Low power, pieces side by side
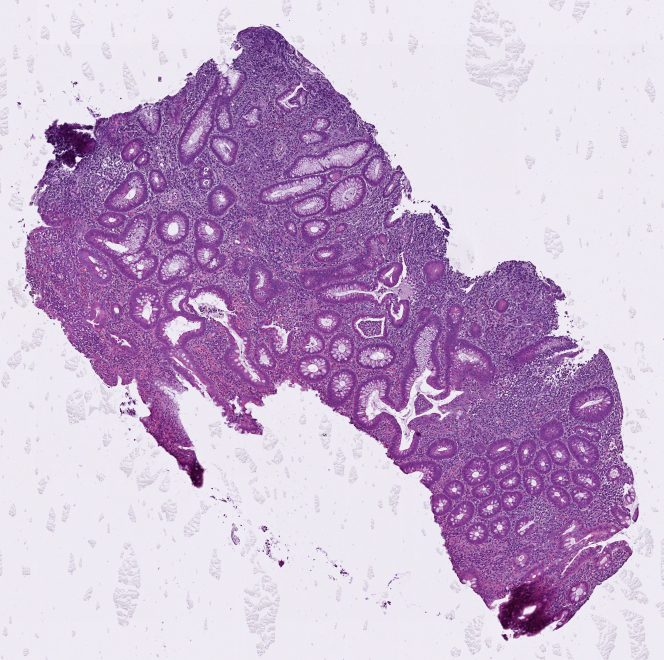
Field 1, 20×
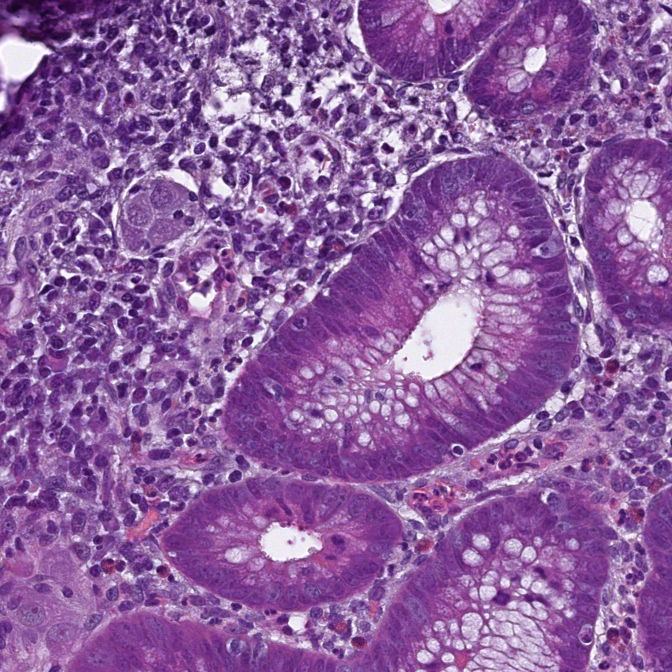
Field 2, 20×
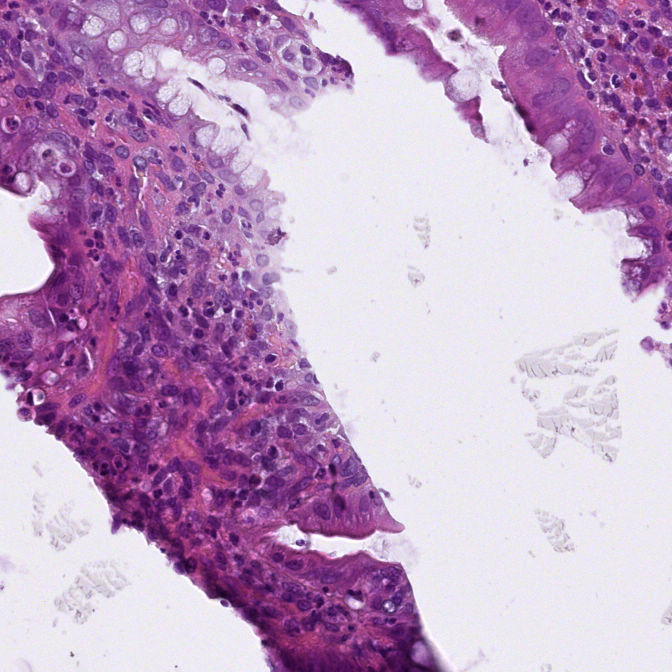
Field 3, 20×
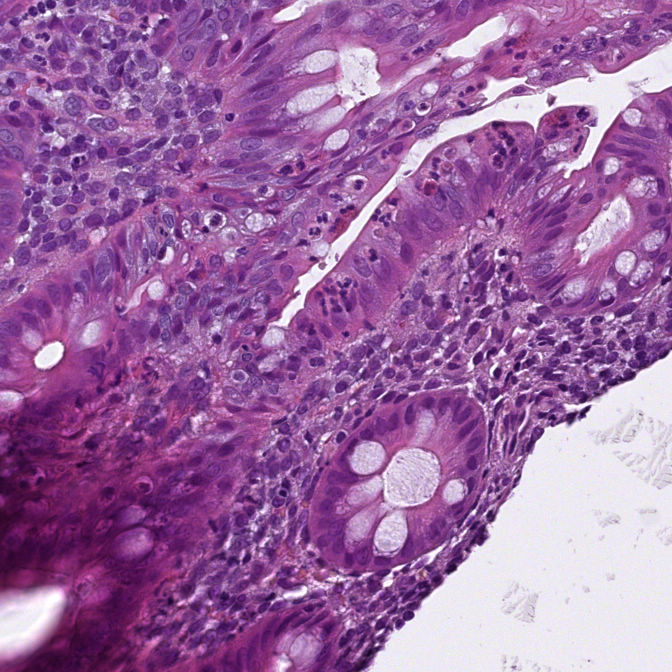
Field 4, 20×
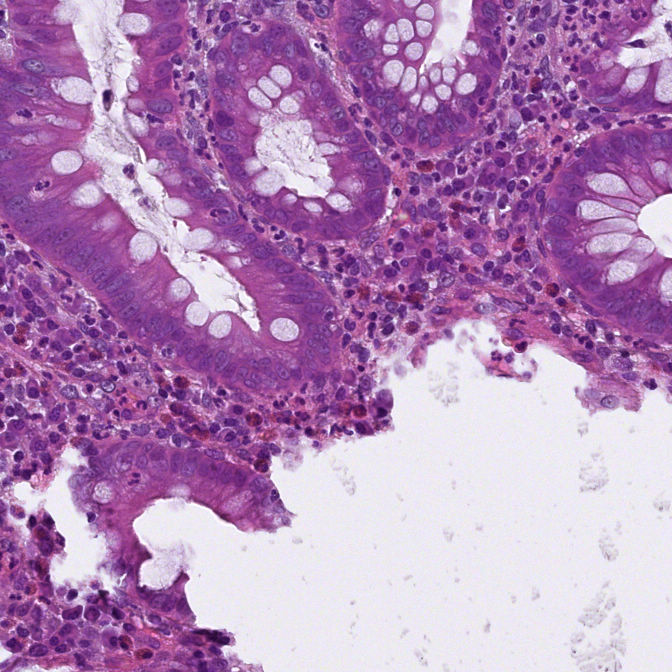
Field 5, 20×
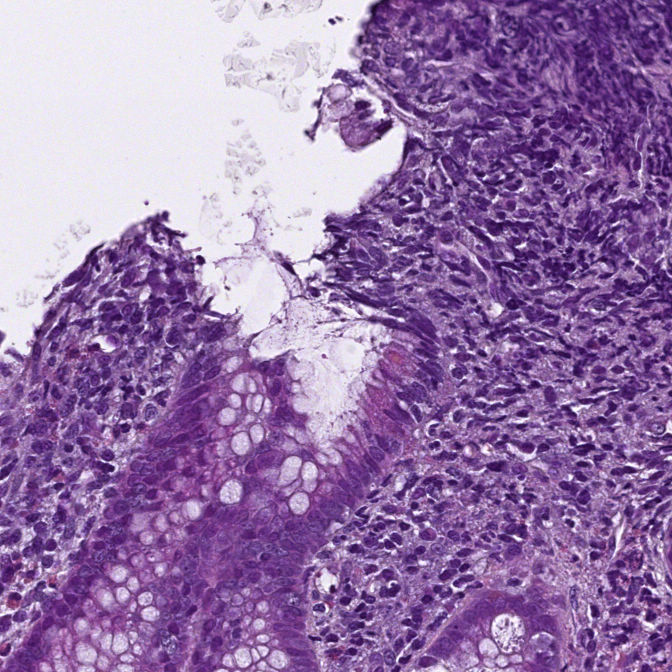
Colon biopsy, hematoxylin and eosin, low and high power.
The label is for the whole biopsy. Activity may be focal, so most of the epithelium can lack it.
Colonic mucosa with active inflammation (intraepithelial neutrophils), in inflammatory bowel disease.